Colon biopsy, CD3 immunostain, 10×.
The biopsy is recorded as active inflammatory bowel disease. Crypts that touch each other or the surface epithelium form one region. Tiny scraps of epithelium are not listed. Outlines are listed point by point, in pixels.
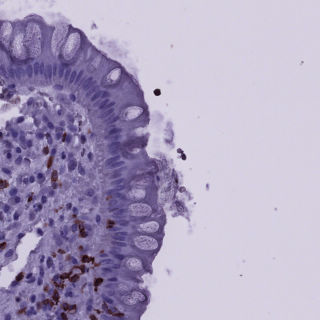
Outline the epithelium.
(0, 19) (0, 86) (14, 96) (63, 93) (90, 124) (101, 231) (93, 249) (97, 304) (89, 319) (144, 319) (151, 303) (146, 279) (168, 225) (163, 168) (149, 152) (145, 91) (123, 63) (69, 22) (49, 22) (38, 14)
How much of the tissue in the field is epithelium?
About 45%.